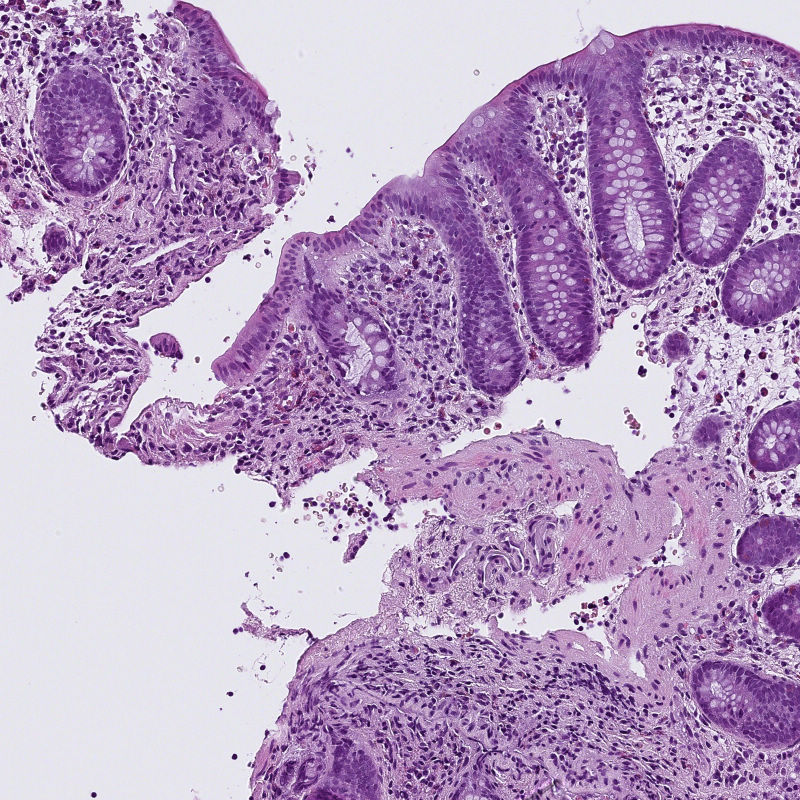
Colon biopsy, H&E, 10×.
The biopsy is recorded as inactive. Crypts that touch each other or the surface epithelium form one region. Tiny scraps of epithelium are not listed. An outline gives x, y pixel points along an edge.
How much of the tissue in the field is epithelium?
About 30%.
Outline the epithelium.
68,69 43,91 36,132 54,179 72,194 90,197 119,174 125,127 111,87 80,68
177,0 174,12 188,34 186,54 200,78 187,110 202,132 215,132 227,115 235,115 261,134 272,134 279,110 243,68 218,22 207,10
799,51 741,29 683,23 624,35 603,30 584,49 533,69 476,110 430,156 420,176 390,181 338,230 289,239 271,289 212,364 215,379 228,386 249,380 298,309 351,393 365,402 398,397 407,378 386,326 328,283 328,268 378,241 393,219 416,219 435,228 453,260 459,340 471,382 493,397 509,394 526,367 526,351 501,267 465,190 469,168 491,179 509,210 529,326 560,363 581,365 596,343 593,271 583,234 532,146 538,103 551,92 582,97 601,257 618,282 638,291 665,274 676,242 695,265 724,262 766,186 756,147 728,138 699,164 674,214 662,155 645,119 650,62 669,52 758,59 799,85
60,227 50,228 44,233 42,238 43,251 53,256 61,254 69,241 68,234
295,170 280,169 273,178 272,194 275,203 281,208 294,197 300,183 300,175
799,234 768,241 730,267 721,301 735,322 749,328 770,322 799,300
149,340 149,345 154,350 154,353 156,355 175,361 178,361 182,358 183,352 178,341 172,335 168,333 160,333 154,335
679,331 668,334 660,345 661,354 669,361 683,359 691,352 692,346 689,338
723,417 714,414 704,418 692,433 693,444 698,448 710,448 718,445 723,440 728,426
799,402 767,412 749,435 748,457 761,472 775,473 799,464
799,519 771,516 748,527 736,548 740,561 750,566 771,568 798,556
798,584 770,597 763,606 766,622 775,632 799,641
381,780 369,752 346,741 334,749 326,776 323,759 314,751 287,750 275,767 273,799 382,799
501,798 494,790 494,787 489,779 484,776 483,770 477,767 473,771 473,773 468,776 449,799
693,670 691,692 720,728 767,750 799,740 799,684 729,660 709,659